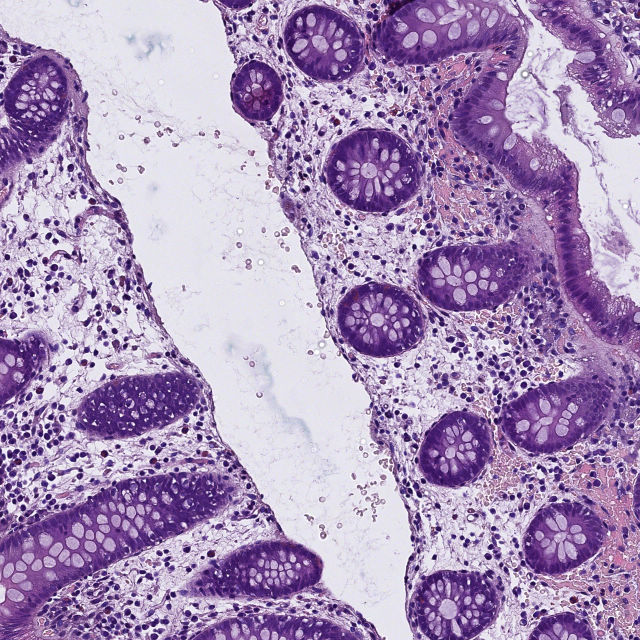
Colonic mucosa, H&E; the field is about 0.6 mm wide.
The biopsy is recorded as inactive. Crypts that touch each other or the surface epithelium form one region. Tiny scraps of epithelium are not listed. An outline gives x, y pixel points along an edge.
Epithelium:
(50, 56) (27, 62) (5, 90) (8, 124) (0, 129) (0, 176) (42, 155) (57, 139) (66, 118) (71, 85) (61, 64)
(251, 62) (232, 83) (232, 101) (239, 114) (247, 120) (263, 122) (278, 111) (284, 89) (274, 69) (263, 62)
(297, 11) (284, 30) (286, 50) (295, 65) (315, 80) (332, 84) (356, 74) (365, 50) (354, 23) (323, 5)
(393, 4) (379, 28) (378, 42) (382, 52) (398, 63) (428, 66) (455, 54) (492, 52) (452, 116) (454, 136) (542, 210) (571, 304) (596, 337) (623, 347) (639, 361) (639, 306) (612, 294) (595, 270) (591, 241) (580, 218) (579, 169) (560, 155) (551, 160) (535, 149) (507, 116) (510, 82) (529, 45) (517, 17) (498, 0)
(529, 0) (533, 15) (574, 53) (571, 67) (596, 111) (607, 120) (618, 116) (639, 130) (639, 86) (627, 79) (609, 37) (585, 13) (582, 0)
(354, 132) (332, 150) (326, 162) (327, 182) (343, 204) (364, 213) (386, 213) (409, 201) (420, 188) (423, 175) (407, 144) (385, 130)
(534, 258) (524, 243) (515, 240) (492, 245) (448, 245) (420, 262) (418, 286) (432, 304) (457, 313) (491, 310) (524, 285)
(37, 331) (19, 338) (0, 338) (0, 409) (30, 386) (49, 357) (48, 341)
(198, 382) (185, 372) (118, 378) (84, 399) (77, 410) (77, 427) (108, 440) (162, 429) (192, 410) (200, 394)
(349, 292) (338, 307) (338, 328) (365, 355) (389, 358) (411, 349) (424, 336) (421, 309) (401, 288) (370, 282)
(610, 381) (601, 373) (583, 372) (541, 385) (505, 408) (503, 428) (513, 443) (532, 453) (567, 449) (605, 419) (614, 396)
(237, 487) (215, 472) (125, 479) (1, 538) (0, 639) (52, 639) (37, 635) (34, 620) (58, 591) (224, 510)
(471, 412) (451, 412) (427, 434) (420, 450) (419, 467) (433, 484) (446, 488) (474, 481) (486, 466) (492, 449) (489, 433) (480, 418)
(582, 503) (551, 504) (536, 514) (522, 542) (526, 560) (535, 571) (553, 577) (569, 572) (605, 544) (604, 522)
(324, 567) (319, 556) (301, 544) (265, 540) (211, 561) (185, 585) (183, 594) (207, 601) (283, 599) (316, 585)
(194, 639) (360, 639) (328, 620) (281, 615) (228, 618) (208, 627)
(417, 587) (413, 612) (429, 639) (472, 639) (489, 628) (500, 611) (497, 591) (477, 572) (441, 570)
(585, 621) (569, 612) (564, 612) (545, 618) (534, 629) (529, 639) (595, 639)
Epithelium makes up about 35% of the tissue, in 18 regions, 8 cut by the border.